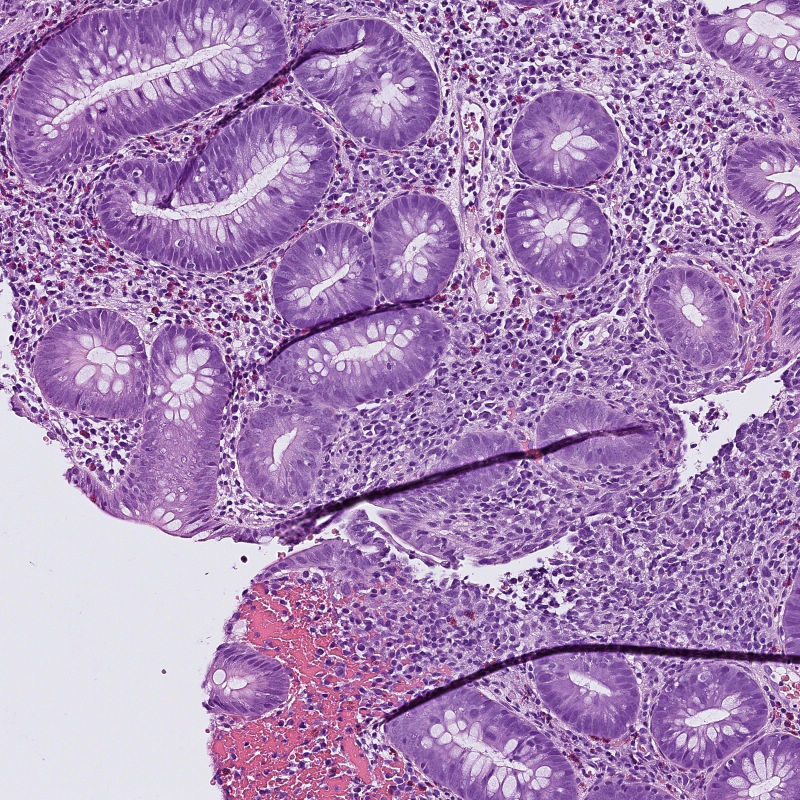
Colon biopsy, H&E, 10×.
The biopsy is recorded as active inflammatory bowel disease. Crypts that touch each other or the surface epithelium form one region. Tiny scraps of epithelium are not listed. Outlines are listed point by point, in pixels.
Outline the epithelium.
275,11 260,0 169,0 74,19 20,82 10,128 19,168 42,187 130,138 269,90 289,53; excluding 227,47 210,57 205,62 200,61 196,64 186,67 181,71 177,71 172,76 165,75 162,79 148,81 132,90 124,89 106,97 101,97 87,105 81,111 75,113 67,120 59,117 59,115 67,110 71,105 81,99 91,96 98,87 109,81 131,75 135,76 137,74 148,73 155,68 164,65 175,64 181,59 188,59 202,50 206,50 218,45 225,45
332,135 296,106 258,108 184,161 125,163 99,188 100,222 143,259 204,274 236,269 310,218 334,171; excluding 287,158 286,163 267,185 249,201 227,214 202,218 171,219 148,212 138,214 132,209 133,202 147,208 162,211 169,210 172,212 181,207 215,205 227,200 231,195 238,193 247,184 247,182 256,174 256,162 262,162 268,158 273,162 279,158
327,29 295,64 302,87 373,147 395,151 425,134 442,100 425,56 379,19 350,19; excluding 372,98 379,95 383,87 386,85 400,85 401,88 399,91 407,99 407,101 405,103 384,102 380,106 375,106 372,102
578,90 549,92 536,99 512,133 511,153 520,170 556,188 529,188 516,195 508,206 505,231 514,257 534,278 556,290 587,283 603,266 611,246 599,206 564,189 600,177 620,147 608,112
704,9 697,26 703,47 775,103 795,134 753,139 727,160 728,193 771,230 778,248 799,249 799,192 770,178 799,167 799,0 760,0 720,13; excluding 748,20 756,12 767,13 780,20 784,20 789,27 796,31 796,33 793,36 781,33 771,38 765,34 755,33 748,25
436,197 396,198 369,235 347,222 318,228 280,262 272,298 303,333 274,351 263,370 293,401 256,413 237,449 239,472 264,501 284,506 309,494 337,428 336,409 407,391 444,354 449,332 422,305 443,289 463,244 453,212; excluding 386,343 384,348 377,354 368,359 358,358 357,359 344,359 339,361 335,360 336,356 342,352 348,351 354,347 360,348 365,345 377,342 385,342
41,340 33,374 49,403 102,419 142,419 140,448 117,487 75,466 65,475 102,511 185,539 248,544 291,525 237,529 214,517 233,387 207,334 172,325 148,349 131,322 96,308 63,319
670,268 648,292 659,332 671,349 699,367 711,369 726,363 736,340 726,291 704,271
799,272 784,295 779,318 780,329 790,342 799,342
519,444 504,433 471,433 446,452 430,473 373,492 374,501 384,510 380,516 387,530 364,509 358,509 348,519 347,538 329,537 284,555 256,578 321,566 367,570 379,566 393,548 430,568 457,570 459,554 430,529 431,517 500,481 523,457
537,428 541,454 580,467 635,465 655,445 651,428 582,397 554,406
799,570 794,589 785,605 782,621 785,651 783,659 799,665
226,641 219,646 205,679 210,709 269,721 288,697 293,669 266,648
384,719 396,749 465,799 579,799 575,772 553,742 461,680; excluding 454,737 462,735 467,735 473,737 477,742 479,742 483,745 489,747 494,753 496,754 497,753 501,753 503,757 511,763 520,763 524,765 526,767 526,769 525,770 521,770 514,767 509,767 507,765 498,765 486,751 484,752 475,751 471,747 465,747 459,744 454,739
538,651 534,657 535,684 546,707 578,732 605,740 620,737 634,723 639,688 632,670 613,647 575,643
728,665 700,666 667,686 651,719 653,737 664,755 687,769 702,770 760,731 768,718 768,703 758,683; excluding 728,713 728,716 723,719 698,726 690,726 686,723 688,718 707,710 721,710
799,739 773,734 748,746 715,775 707,799 799,799
585,799 675,799 653,786 621,782 601,786
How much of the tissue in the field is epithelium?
About 40%.